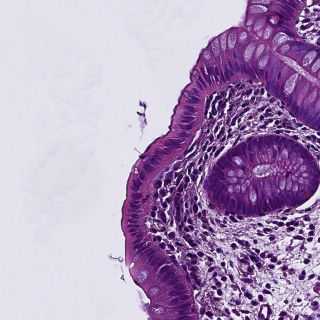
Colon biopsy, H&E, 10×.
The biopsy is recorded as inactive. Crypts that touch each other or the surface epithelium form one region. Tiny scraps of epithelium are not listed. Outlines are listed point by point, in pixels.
Epithelium:
310,0 248,0 242,21 200,52 167,132 134,165 121,228 126,263 148,299 149,319 200,319 183,274 149,230 154,179 191,145 204,126 213,95 235,82 260,83 296,119 319,132 319,46 297,29
319,166 289,137 259,135 231,148 213,166 204,191 220,213 257,218 307,202 319,187
Epithelium makes up about 50% of the tissue, in 2 regions, 2 cut by the border.